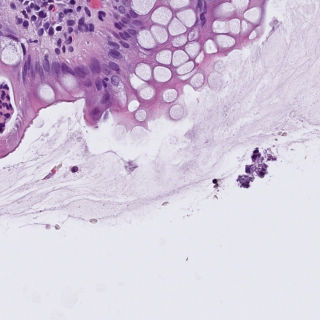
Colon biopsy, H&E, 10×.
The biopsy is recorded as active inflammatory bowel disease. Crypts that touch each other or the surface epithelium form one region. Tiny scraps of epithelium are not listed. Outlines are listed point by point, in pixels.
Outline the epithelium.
(269, 0) (154, 0) (145, 12) (135, 0) (116, 0) (71, 57) (36, 49) (0, 19) (0, 159) (42, 109) (82, 100) (93, 127) (110, 116) (137, 127) (169, 117) (184, 87) (206, 77) (216, 58) (261, 36)
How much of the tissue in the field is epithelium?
About 45%.